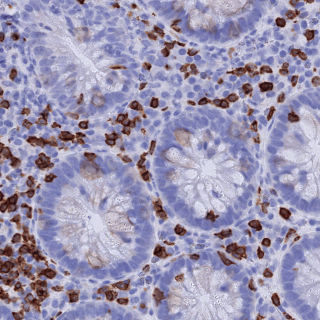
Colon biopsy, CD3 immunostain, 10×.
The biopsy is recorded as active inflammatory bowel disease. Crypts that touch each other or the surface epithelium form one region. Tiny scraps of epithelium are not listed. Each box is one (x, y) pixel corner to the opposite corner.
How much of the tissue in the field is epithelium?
About 50%.
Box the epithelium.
(20, 0) to (139, 118)
(146, 0) to (268, 43)
(154, 108) to (257, 231)
(267, 89) to (319, 214)
(38, 153) to (154, 279)
(155, 251) to (255, 319)
(280, 235) to (319, 319)
(58, 303) to (141, 319)